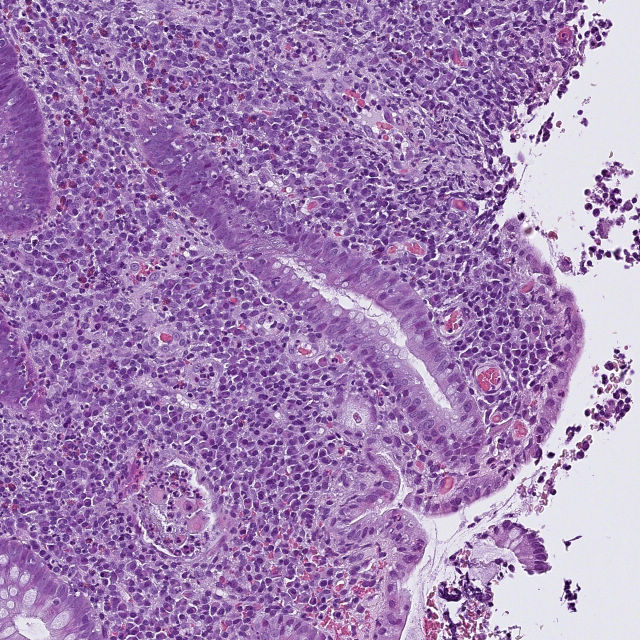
Colonic mucosa, H&E; the field is about 0.6 mm wide.
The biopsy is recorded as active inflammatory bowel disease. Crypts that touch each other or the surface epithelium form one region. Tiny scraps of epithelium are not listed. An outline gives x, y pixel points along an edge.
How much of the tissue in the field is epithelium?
About 20%.
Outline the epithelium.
0,26 0,230 18,235 50,210 51,169 38,100
146,118 136,127 142,149 182,202 268,291 290,304 314,331 384,378 424,441 461,480 451,494 409,493 397,503 402,473 370,435 364,447 382,479 350,500 332,520 342,540 361,543 375,538 391,550 384,605 373,639 401,639 411,606 403,585 428,543 414,513 430,518 455,514 503,490 523,465 541,455 584,342 577,300 567,288 558,286 540,250 522,237 521,223 509,220 504,227 506,246 562,307 566,340 530,440 501,472 483,473 487,436 482,418 419,296 372,260 299,222 288,221 259,196 245,193 172,120; excluding 289,262 294,261 298,266 306,270 314,280 321,280 327,288 338,292 353,294 357,297 363,298 373,306 378,307 384,313 389,315 397,323 399,329 406,338 405,345 409,353 423,363 426,370 434,380 438,391 448,403 450,409 446,411 434,399 419,373 407,360 399,354 399,347 393,343 385,334 382,333 382,330 378,325 361,312 345,308 338,303 326,298 319,289 300,276
0,309 0,401 30,412 43,405 43,388
0,538 0,639 30,639 16,626 17,617 42,621 49,631 45,639 107,639 83,596 25,546
247,639 326,639 320,631 294,617 264,619
490,529 495,544 512,552 527,573 533,575 548,571 548,554 543,541 535,531 509,520 494,525